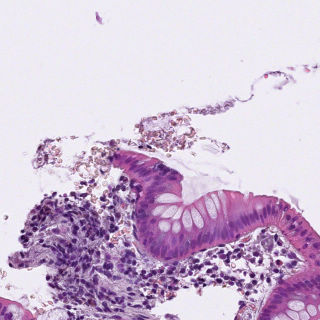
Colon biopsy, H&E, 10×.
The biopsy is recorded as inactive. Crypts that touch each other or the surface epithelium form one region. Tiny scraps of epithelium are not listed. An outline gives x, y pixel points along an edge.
Epithelium:
107,157 109,167 142,189 133,214 137,240 152,257 177,261 258,229 276,229 305,267 278,282 257,319 319,319 319,234 291,205 274,196 211,191 186,202 182,175 159,159 131,150 115,150
0,296 0,319 38,319 23,304
Epithelium makes up about 30% of the tissue, in 2 regions, 2 cut by the border.